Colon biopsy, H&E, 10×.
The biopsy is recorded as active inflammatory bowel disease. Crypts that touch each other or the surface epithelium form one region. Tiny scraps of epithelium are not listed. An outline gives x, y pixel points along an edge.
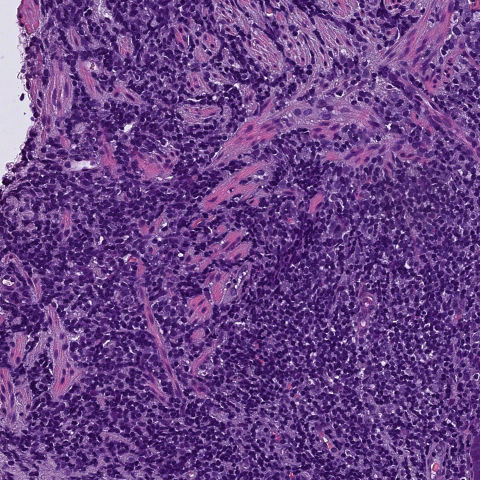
There is no epithelium in this field.